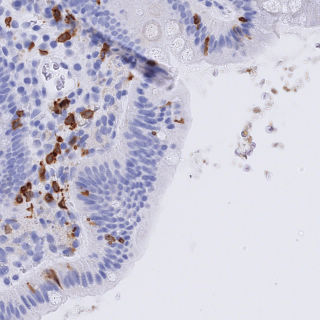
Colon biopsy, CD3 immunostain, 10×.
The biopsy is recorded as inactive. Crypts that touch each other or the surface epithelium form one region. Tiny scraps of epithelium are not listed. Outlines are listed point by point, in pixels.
Epithelium:
0,47 0,204 21,204 30,197 34,165 25,113
319,0 222,0 235,15 231,21 208,21 188,0 56,0 103,29 138,76 118,146 71,178 88,230 87,255 0,293 0,319 41,319 68,298 100,295 134,262 149,232 147,215 176,170 173,159 180,157 190,122 186,100 168,96 178,74 169,54 186,65 246,62 280,37 281,23 319,27
Epithelium makes up about 55% of the tissue, in 2 regions, 2 cut by the border.